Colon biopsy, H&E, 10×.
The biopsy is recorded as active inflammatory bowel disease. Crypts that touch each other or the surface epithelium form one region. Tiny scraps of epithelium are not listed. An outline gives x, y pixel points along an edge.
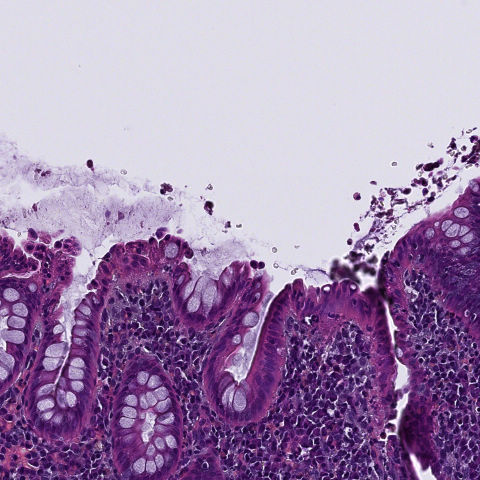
Epithelium makes up about 45% of the tissue, in 3 regions, 3 cut by the border.
Epithelium:
(479, 177) (451, 206) (416, 224) (383, 258) (374, 286) (361, 290) (351, 279) (314, 287) (297, 280) (278, 294) (265, 315) (269, 285) (257, 263) (234, 259) (218, 274) (197, 274) (188, 263) (190, 247) (169, 234) (114, 246) (87, 294) (72, 309) (62, 298) (74, 279) (82, 249) (78, 239) (63, 238) (50, 248) (31, 241) (22, 248) (0, 230) (0, 394) (20, 373) (39, 320) (42, 339) (26, 392) (26, 413) (46, 437) (76, 435) (93, 401) (105, 302) (114, 285) (149, 266) (171, 285) (175, 307) (190, 326) (207, 325) (232, 310) (205, 364) (206, 392) (223, 419) (243, 424) (266, 411) (286, 356) (287, 326) (294, 319) (349, 319) (370, 338) (374, 379) (390, 420) (398, 411) (399, 366) (407, 369) (408, 402) (398, 434) (387, 441) (389, 477) (419, 479) (411, 459) (415, 456) (436, 479) (447, 479) (434, 453) (431, 399) (418, 356) (407, 341) (406, 274) (417, 268) (432, 280) (438, 297) (461, 317) (479, 348); excluding (260, 325) (261, 328) (252, 362) (246, 375) (242, 379) (240, 379) (233, 372) (233, 368) (240, 361) (239, 353) (243, 348) (247, 346) (248, 335) (255, 327)
(143, 356) (129, 365) (114, 402) (114, 457) (125, 479) (165, 479) (182, 450) (182, 412) (161, 366)
(215, 459) (205, 455) (193, 464) (184, 479) (224, 479)